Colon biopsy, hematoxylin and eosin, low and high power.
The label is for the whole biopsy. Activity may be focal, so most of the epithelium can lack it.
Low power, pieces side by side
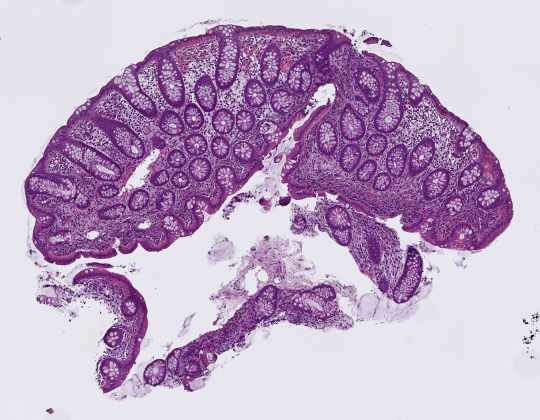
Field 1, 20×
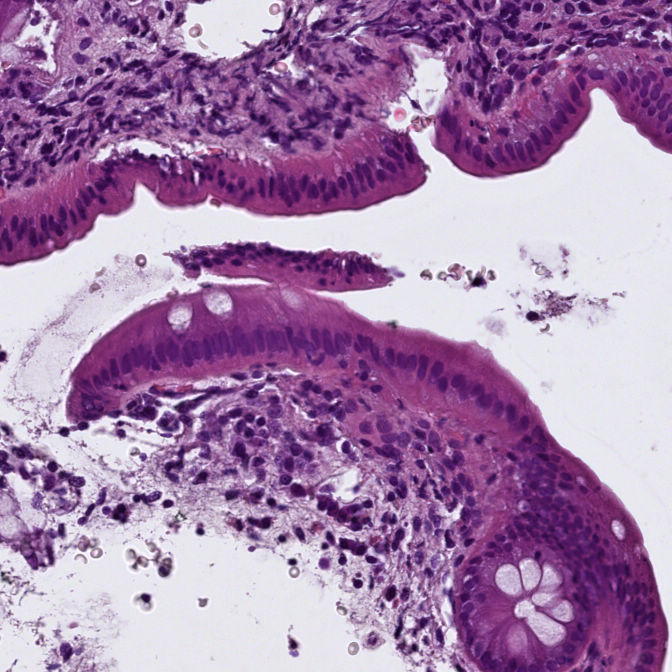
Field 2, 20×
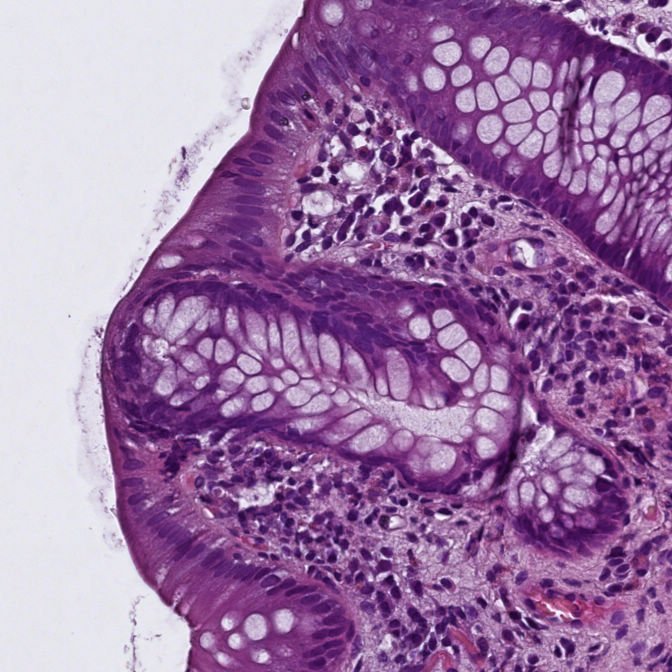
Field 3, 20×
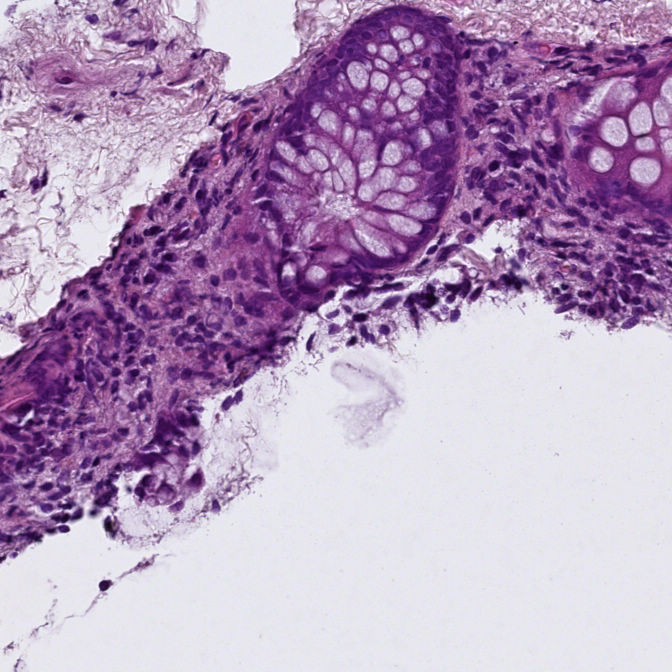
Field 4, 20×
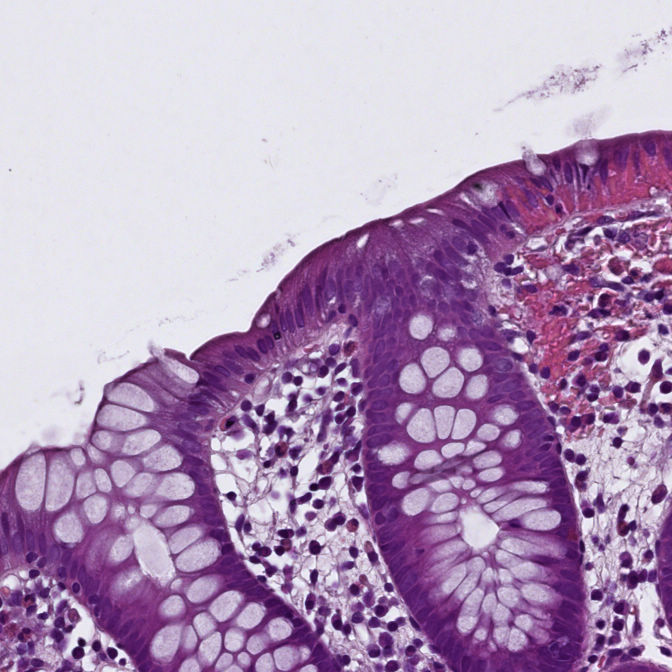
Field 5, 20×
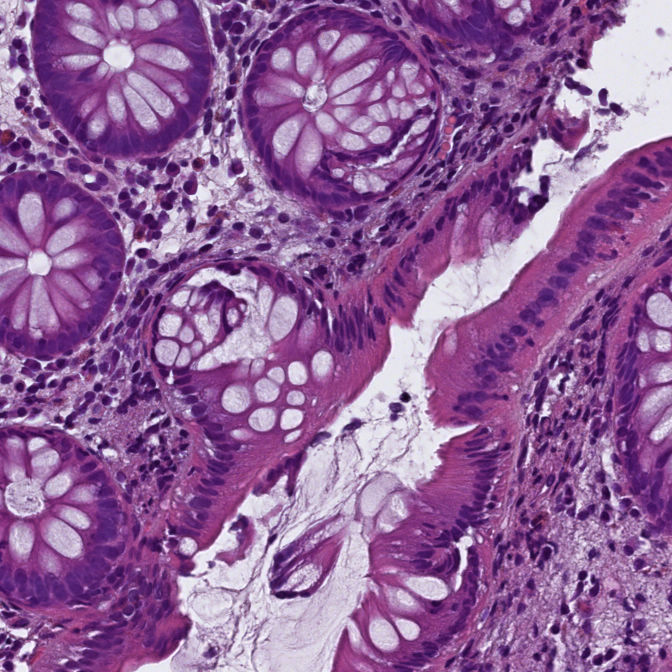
Colonic mucosa without active inflammation.